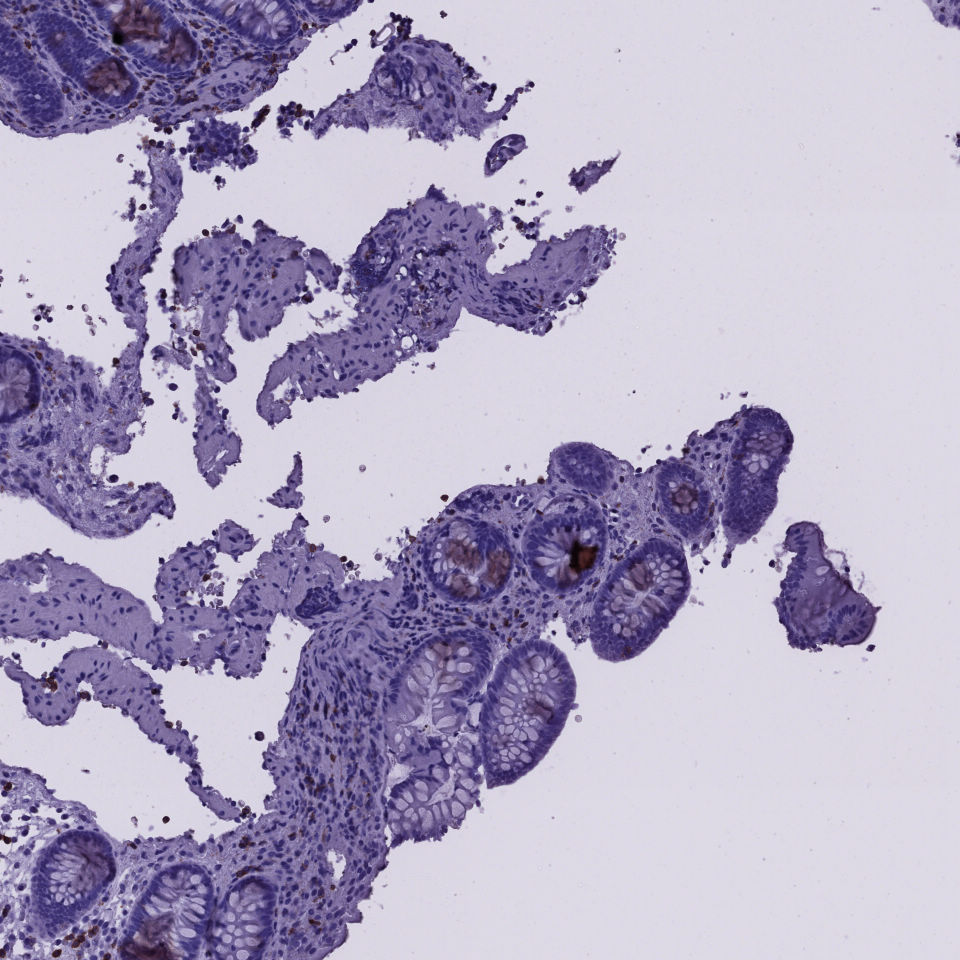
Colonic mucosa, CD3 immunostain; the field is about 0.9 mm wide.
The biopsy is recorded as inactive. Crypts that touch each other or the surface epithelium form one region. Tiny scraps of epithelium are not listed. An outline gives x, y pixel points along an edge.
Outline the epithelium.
0,17 0,76 13,88 21,113 37,126 58,122 64,113 62,93
35,16 35,32 47,52 87,93 112,107 134,99 138,88 134,76 74,22 48,11
83,0 116,42 144,66 175,80 191,75 199,58 198,44 159,0
187,0 241,37 260,46 287,44 295,37 298,29 298,19 287,0
301,0 304,6 322,21 336,21 346,17 360,3 360,0
378,65 376,82 391,98 417,100 431,93 428,74 412,59 398,55 384,59
0,347 0,425 12,425 37,407 40,375 26,354
579,494 564,492 535,512 524,535 523,552 530,573 540,586 552,592 569,592 594,573 607,550 607,525 594,503
558,450 554,456 564,477 573,486 591,494 600,494 608,490 614,472 609,461 597,448 589,443 574,442
669,460 660,466 655,483 661,512 680,534 695,537 707,526 713,512 710,487 695,467
769,409 755,410 747,417 727,459 722,524 736,543 756,534 774,510 779,474 789,460 789,427
556,646 531,639 514,648 476,719 465,700 491,671 495,649 488,637 458,629 409,655 383,700 385,746 392,764 408,770 387,784 381,832 391,845 459,827 483,785 510,784 548,753 576,695 574,673
441,521 421,550 423,571 432,587 460,605 477,605 499,596 511,580 513,555 508,538 493,524 456,516
671,542 646,542 621,561 600,588 589,622 591,644 599,656 610,661 632,658 683,606 690,575 684,553
794,524 784,542 792,556 777,601 791,643 816,648 864,641 874,626 875,610 846,574 835,568 817,524
103,835 73,830 41,851 31,883 30,925 43,940 75,924 116,878 113,846
118,948 119,959 199,959 206,943 215,959 262,959 273,934 276,887 250,876 218,898 200,865 168,867 136,903
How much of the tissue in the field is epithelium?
About 25%.